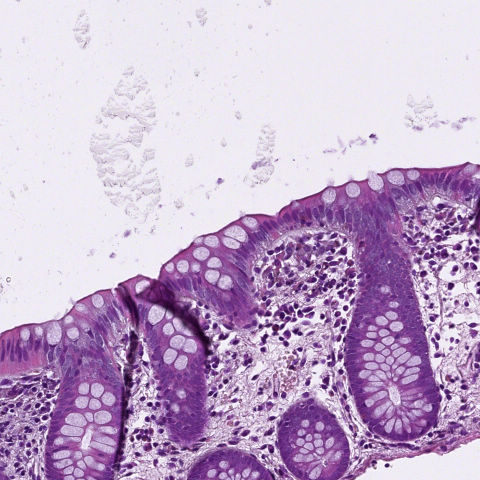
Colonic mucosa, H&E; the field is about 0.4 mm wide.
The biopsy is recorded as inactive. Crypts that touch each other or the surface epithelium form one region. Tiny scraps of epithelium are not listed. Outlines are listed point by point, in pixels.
Epithelium:
(479, 163) (395, 167) (379, 173) (376, 185) (371, 178) (351, 179) (297, 198) (274, 214) (244, 215) (196, 239) (155, 278) (139, 274) (80, 299) (59, 319) (3, 332) (0, 377) (49, 368) (61, 378) (45, 443) (46, 479) (113, 479) (127, 394) (115, 350) (131, 323) (144, 335) (169, 435) (182, 444) (199, 439) (209, 422) (211, 343) (194, 304) (250, 328) (258, 320) (253, 265) (300, 230) (338, 230) (356, 250) (360, 282) (344, 365) (362, 420) (394, 442) (425, 435) (437, 424) (442, 399) (411, 260) (402, 246) (402, 220) (419, 204) (445, 199) (470, 211) (479, 236)
(187, 476) (187, 479) (273, 479) (254, 456) (232, 448) (218, 449) (203, 455)
(298, 400) (278, 425) (277, 447) (284, 463) (298, 479) (340, 479) (351, 462) (346, 433) (321, 403) (313, 398)
Epithelium makes up about 50% of the tissue, in 3 regions, 3 cut by the border.